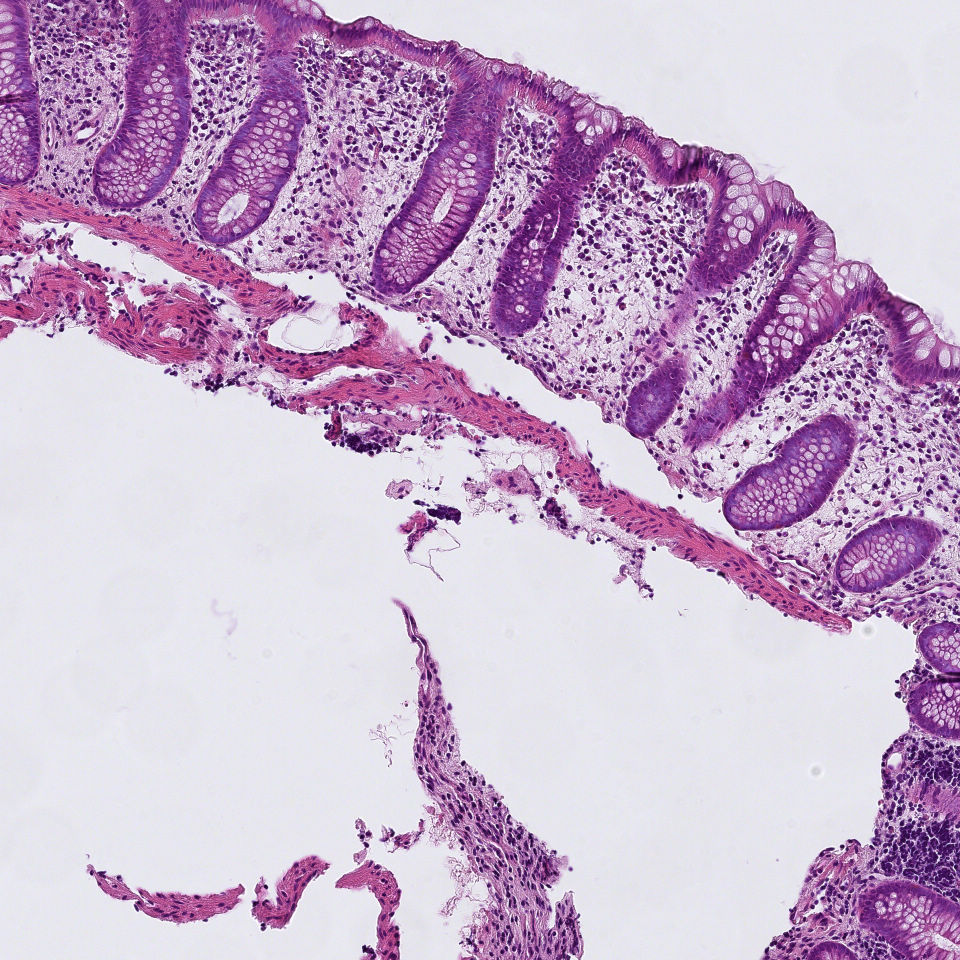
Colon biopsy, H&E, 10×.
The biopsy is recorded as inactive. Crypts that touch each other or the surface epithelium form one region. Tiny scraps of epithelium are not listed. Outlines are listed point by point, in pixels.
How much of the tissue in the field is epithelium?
About 30%.
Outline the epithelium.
(0, 0) (0, 184) (16, 188) (40, 168) (43, 122) (25, 0)
(121, 0) (131, 14) (133, 48) (122, 122) (93, 168) (92, 191) (105, 208) (122, 212) (146, 205) (182, 162) (192, 123) (187, 53) (193, 24) (249, 18) (265, 31) (269, 45) (249, 116) (195, 201) (193, 218) (204, 241) (220, 248) (240, 242) (274, 211) (296, 169) (310, 117) (293, 45) (301, 37) (321, 36) (348, 50) (379, 48) (439, 69) (454, 86) (445, 132) (376, 248) (373, 282) (384, 295) (400, 296) (423, 283) (464, 240) (495, 176) (508, 106) (521, 101) (551, 116) (560, 136) (549, 180) (525, 211) (496, 270) (491, 318) (503, 334) (516, 337) (538, 324) (583, 189) (611, 153) (627, 150) (663, 184) (705, 182) (713, 191) (704, 244) (688, 274) (696, 292) (712, 294) (736, 281) (771, 234) (796, 237) (794, 255) (748, 333) (726, 388) (684, 427) (686, 446) (696, 451) (723, 435) (859, 316) (873, 316) (889, 332) (892, 363) (906, 380) (959, 385) (959, 346) (943, 340) (922, 308) (894, 295) (870, 265) (840, 261) (826, 222) (787, 185) (760, 181) (738, 155) (658, 136) (563, 81) (455, 42) (400, 32) (372, 16) (340, 22) (311, 0)
(682, 358) (668, 358) (632, 391) (625, 426) (634, 437) (652, 436) (671, 417) (688, 380) (688, 366)
(853, 426) (827, 414) (795, 432) (773, 460) (753, 467) (728, 492) (723, 503) (728, 523) (742, 532) (771, 532) (810, 517) (851, 461) (857, 440)
(937, 529) (910, 516) (893, 516) (871, 525) (841, 550) (834, 578) (841, 588) (856, 595) (892, 586) (928, 560) (940, 541)
(943, 621) (918, 639) (924, 658) (941, 675) (915, 689) (907, 708) (925, 731) (959, 742) (959, 623)
(860, 897) (862, 924) (906, 959) (959, 959) (955, 903) (905, 881) (884, 882)
(807, 959) (859, 959) (856, 954) (842, 944) (833, 942) (825, 942) (819, 944) (811, 951)